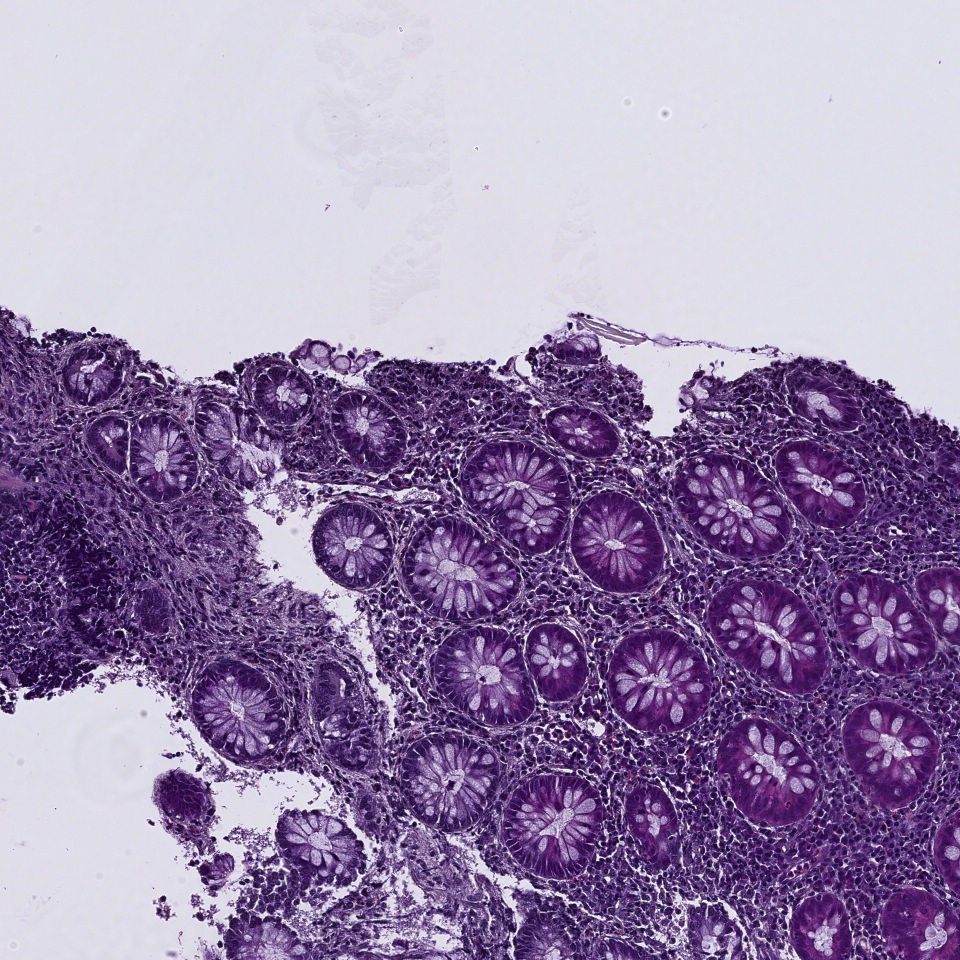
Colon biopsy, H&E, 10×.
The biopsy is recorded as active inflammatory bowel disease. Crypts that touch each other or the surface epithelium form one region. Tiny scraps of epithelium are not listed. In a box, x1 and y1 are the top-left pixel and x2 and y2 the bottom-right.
Epithelium makes up about 35% of the tissue, in 36 regions, 8 cut by the border.
Epithelium:
x1=61 y1=345 x2=124 y2=406
x1=254 y1=363 x2=314 y2=425
x1=297 y1=339 x2=383 y2=376
x1=552 y1=334 x2=601 y2=366
x1=787 y1=374 x2=861 y2=431
x1=86 y1=414 x2=199 y2=502
x1=195 y1=393 x2=286 y2=488
x1=312 y1=503 x2=395 y2=591
x1=332 y1=392 x2=407 y2=474
x1=460 y1=441 x2=572 y2=555
x1=546 y1=405 x2=619 y2=459
x1=571 y1=492 x2=665 y2=593
x1=674 y1=452 x2=790 y2=559
x1=776 y1=441 x2=866 y2=529
x1=938 y1=443 x2=959 y2=490
x1=135 y1=588 x2=171 y2=632
x1=402 y1=517 x2=522 y2=622
x1=431 y1=624 x2=588 y2=728
x1=606 y1=629 x2=712 y2=734
x1=708 y1=580 x2=829 y2=693
x1=834 y1=569 x2=959 y2=675
x1=191 y1=659 x2=287 y2=766
x1=311 y1=661 x2=380 y2=773
x1=400 y1=733 x2=502 y2=834
x1=718 y1=718 x2=820 y2=825
x1=843 y1=701 x2=939 y2=807
x1=157 y1=771 x2=206 y2=819
x1=276 y1=809 x2=366 y2=888
x1=501 y1=774 x2=605 y2=879
x1=625 y1=785 x2=682 y2=869
x1=790 y1=895 x2=853 y2=959
x1=882 y1=889 x2=959 y2=959
x1=935 y1=812 x2=959 y2=895
x1=224 y1=913 x2=314 y2=959
x1=514 y1=911 x2=671 y2=959
x1=687 y1=905 x2=746 y2=959